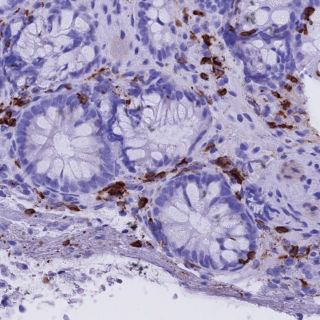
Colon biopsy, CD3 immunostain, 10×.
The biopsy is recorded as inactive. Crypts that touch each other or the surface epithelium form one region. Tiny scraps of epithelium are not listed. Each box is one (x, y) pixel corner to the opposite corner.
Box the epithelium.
(0, 0) to (103, 102)
(15, 70) to (214, 195)
(135, 0) to (185, 62)
(188, 0) to (319, 86)
(148, 171) to (259, 276)
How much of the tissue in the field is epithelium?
About 45%.